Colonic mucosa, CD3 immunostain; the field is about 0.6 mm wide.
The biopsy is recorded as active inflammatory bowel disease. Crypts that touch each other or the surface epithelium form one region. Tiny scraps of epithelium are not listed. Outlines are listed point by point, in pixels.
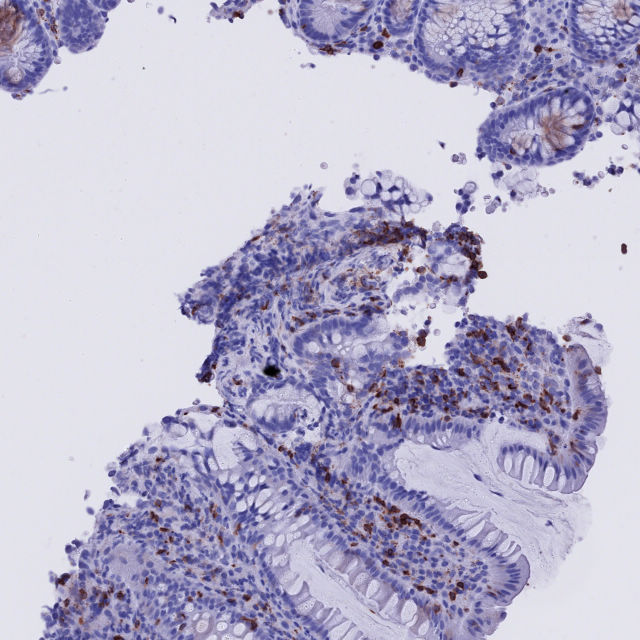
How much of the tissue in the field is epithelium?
About 45%.
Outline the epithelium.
0,0 0,84 10,91 29,93 52,65 52,46 30,6 23,0
64,44 75,53 92,50 104,33 102,14 116,7 121,0 63,0 56,13 56,27
299,24 312,40 334,42 355,29 378,0 300,0
385,2 384,23 391,34 406,34 415,24 419,56 427,68 446,78 494,82 511,72 519,60 522,0
593,102 567,88 494,113 480,129 478,148 493,163 555,165 584,143 595,118
572,0 568,16 572,46 590,64 611,63 639,36 639,0
627,92 612,107 606,120 619,131 638,133 639,146 639,92
342,184 347,199 360,199 364,206 394,219 424,212 434,201 429,191 417,188 403,175 387,168 370,172 365,178 356,169
471,256 451,239 433,239 424,256 427,265 411,283 395,292 392,301 417,305 458,300 470,273
472,180 468,180 461,187 453,190 454,194 457,196 454,208 459,217 463,217 474,205 475,193 479,189 476,183
609,401 601,363 570,343 564,350 575,423 561,452 549,454 522,441 497,445 485,426 448,417 376,421 355,440 343,463 353,478 374,484 490,565 491,584 461,626 350,543 283,461 219,410 191,405 148,423 136,450 197,467 290,616 321,639 488,639 527,583 528,558 496,524 493,511 410,484 398,451 412,444 466,455 473,447 488,467 516,482 570,494 585,484 596,462; excluding 297,555 301,552 307,552 318,568 340,580 372,617 380,621 379,626 376,629 372,629 368,625 353,620 332,601 323,601 316,596 310,584 312,576 301,572 295,566; excluding 220,431 226,430 233,434 231,451 235,459 233,465 224,465 221,462 222,452 215,444
408,332 391,329 388,310 370,305 359,318 337,317 318,323 298,336 292,346 311,380 255,381 245,400 247,415 274,433 289,431 316,414 351,415 389,369 406,359
114,555 114,567 142,610 170,639 275,639 251,616 143,553 125,547